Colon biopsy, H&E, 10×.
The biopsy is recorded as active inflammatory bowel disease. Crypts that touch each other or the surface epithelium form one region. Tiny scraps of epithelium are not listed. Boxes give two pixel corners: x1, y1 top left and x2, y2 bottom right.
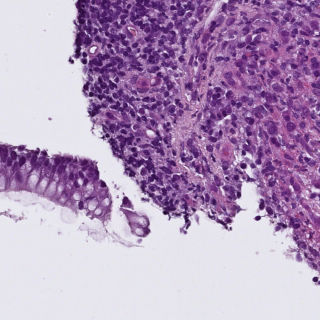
Epithelium makes up about 10% of the tissue, in 2 regions, 1 cut by the border.
Epithelium:
x1=0 y1=144 x2=113 y2=222
x1=119 y1=195 x2=151 y2=242